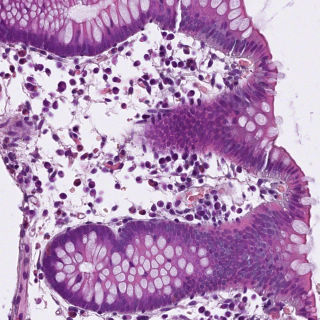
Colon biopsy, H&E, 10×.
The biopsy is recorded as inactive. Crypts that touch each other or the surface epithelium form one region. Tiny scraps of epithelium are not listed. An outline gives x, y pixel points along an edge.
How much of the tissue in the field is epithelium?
About 50%.
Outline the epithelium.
0,0 0,42 68,58 98,55 150,23 173,31 179,4 177,31 242,60 250,75 229,92 160,111 146,127 147,141 162,151 214,152 287,184 281,199 222,226 147,219 117,232 93,223 71,228 44,252 50,287 101,314 149,312 186,298 253,290 285,303 291,312 283,319 296,319 293,312 318,319 308,258 312,197 304,172 275,144 280,74 244,0